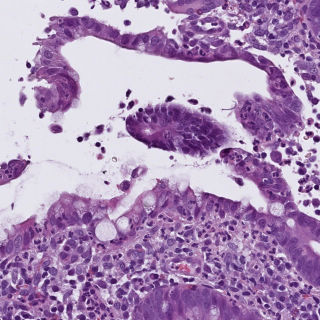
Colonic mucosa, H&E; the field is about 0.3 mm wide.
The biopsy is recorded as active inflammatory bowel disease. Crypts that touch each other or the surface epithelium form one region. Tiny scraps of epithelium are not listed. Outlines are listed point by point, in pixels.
Epithelium makes up about 40% of the tissue, in 3 regions, 3 cut by the border.
Epithelium:
52,25 35,60 34,74 39,82 44,80 46,83 35,88 37,103 53,113 67,110 80,91 75,73 61,48 88,36 169,60 204,64 245,61 264,72 268,95 256,94 245,101 237,113 243,128 253,137 252,153 224,147 228,135 220,124 176,104 149,105 126,121 126,128 132,137 155,149 195,158 219,150 225,163 254,182 266,205 254,207 205,192 197,193 189,186 182,187 165,179 144,191 123,212 119,211 123,203 120,197 100,199 68,193 41,218 32,216 5,227 0,237 0,258 28,249 38,239 70,227 85,227 96,245 114,250 132,242 144,226 160,214 177,214 185,218 233,216 271,236 297,271 319,287 319,221 298,208 279,169 265,160 267,154 260,146 270,149 269,155 275,162 272,152 277,152 279,146 287,149 297,145 293,140 282,138 291,133 297,135 297,127 302,127 302,102 272,60 237,47 230,40 230,24 210,14 224,5 223,0 168,2 169,12 186,16 177,28 180,43 159,28 139,33 122,32 88,16 63,17
22,162 19,160 12,160 0,164 0,186 8,184 22,174 25,167
132,319 264,319 257,313 231,302 213,289 201,285 180,285 155,289 136,307